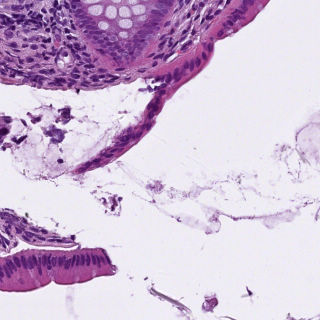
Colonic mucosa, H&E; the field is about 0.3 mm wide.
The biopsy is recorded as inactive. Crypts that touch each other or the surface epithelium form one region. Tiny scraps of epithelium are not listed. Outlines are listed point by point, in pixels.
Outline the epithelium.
86,43 109,66 127,70 145,63 177,0 69,0
271,0 232,0 223,15 193,48 149,76 151,84 148,90 152,96 135,122 116,134 108,145 75,172 81,175 104,167 137,144 154,126 165,103 209,64 215,51 215,43 231,37 251,23
117,268 106,250 99,247 28,249 0,256 0,291 25,293 51,282 63,286 110,276
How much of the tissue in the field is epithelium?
About 35%.